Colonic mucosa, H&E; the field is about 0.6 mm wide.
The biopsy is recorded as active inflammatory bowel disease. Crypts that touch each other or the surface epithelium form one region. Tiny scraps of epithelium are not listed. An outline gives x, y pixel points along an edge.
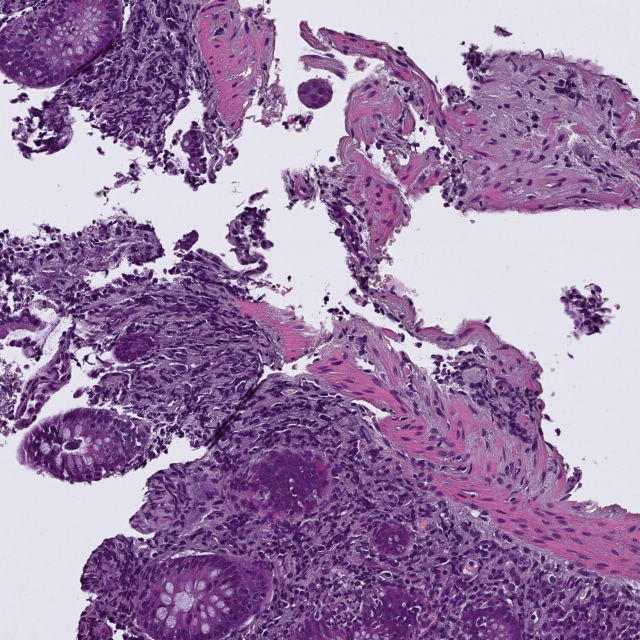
Epithelium:
(121, 1) (57, 0) (37, 16) (18, 19) (0, 34) (0, 70) (34, 89) (79, 75) (114, 48) (124, 19)
(193, 123) (184, 135) (181, 146) (188, 155) (191, 169) (199, 171) (205, 160) (204, 141) (198, 126)
(322, 78) (314, 78) (302, 84) (298, 91) (299, 99) (310, 109) (316, 110) (322, 108) (332, 99) (333, 90) (331, 85)
(41, 323) (37, 317) (28, 312) (17, 316) (0, 315) (0, 340) (14, 332) (35, 332) (40, 328)
(151, 340) (144, 333) (136, 336) (126, 335) (117, 344) (113, 352) (114, 356) (125, 363) (140, 359) (150, 351)
(21, 453) (35, 469) (66, 482) (88, 483) (130, 461) (147, 444) (148, 433) (140, 423) (110, 411) (77, 408) (37, 425) (25, 437)
(271, 453) (251, 477) (250, 500) (262, 511) (276, 517) (299, 516) (312, 511) (329, 485) (325, 466) (290, 451)
(267, 563) (225, 554) (150, 562) (133, 588) (137, 621) (155, 639) (220, 639) (266, 603) (272, 590)
(415, 603) (398, 588) (358, 592) (312, 613) (291, 639) (410, 639)
(372, 523) (370, 538) (380, 552) (398, 556) (406, 551) (412, 538) (410, 531) (406, 527) (388, 521) (375, 521)
(463, 608) (462, 617) (469, 639) (523, 639) (521, 623) (506, 602) (476, 600)
Epithelium makes up about 15% of the tissue, in 11 regions, 5 cut by the border.